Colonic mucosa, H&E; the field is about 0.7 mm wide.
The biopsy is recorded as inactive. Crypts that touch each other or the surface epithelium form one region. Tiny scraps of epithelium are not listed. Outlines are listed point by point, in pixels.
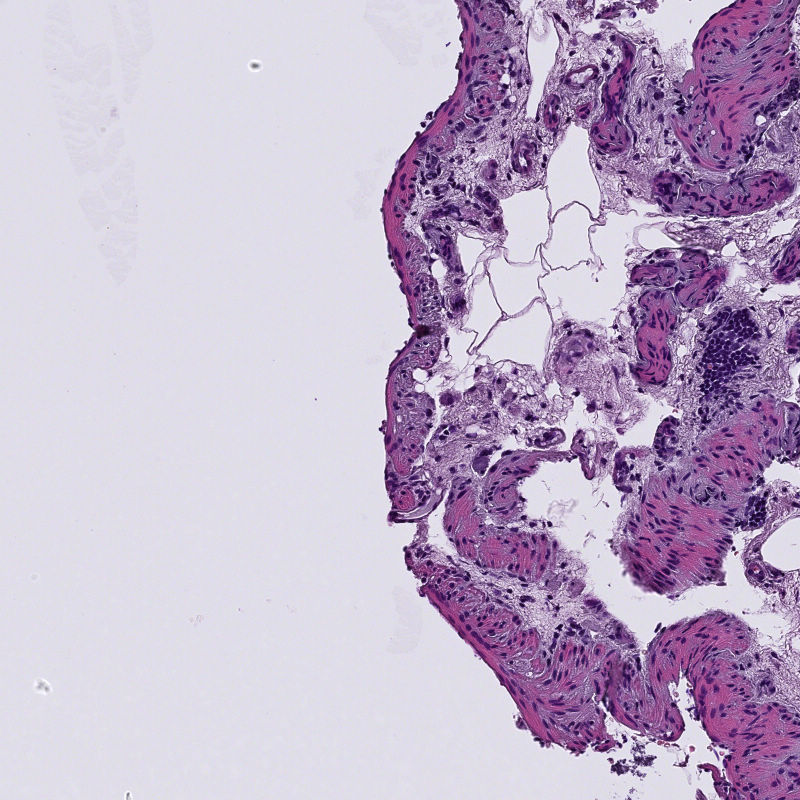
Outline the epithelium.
There is no epithelium in this field.